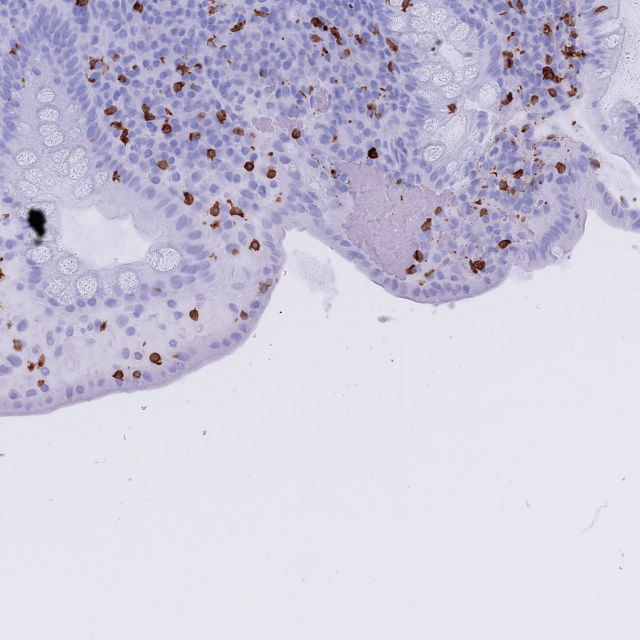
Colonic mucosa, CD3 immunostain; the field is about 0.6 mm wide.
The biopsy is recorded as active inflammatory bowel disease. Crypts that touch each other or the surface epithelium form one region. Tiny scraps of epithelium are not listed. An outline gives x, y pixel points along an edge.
Epithelium:
42,2 0,46 0,202 34,301 68,317 210,283 209,236 125,160 90,89 75,13; excluding 64,213 102,205 117,206 118,209 109,215 111,219 130,219 137,232 144,236 155,234 157,238 142,260 97,267 87,258 62,246
365,0 409,99 409,162 434,190 448,190 480,159 493,116 511,98 504,47 466,0
577,0 594,127 639,176 639,97 623,90 634,80 639,44 626,14 634,0
639,208 613,194 600,177 603,163 599,155 589,148 555,164 550,195 540,209 547,219 529,241 503,247 483,267 467,269 456,263 448,273 411,279 383,272 370,253 327,219 321,191 301,169 290,169 284,197 261,222 261,253 244,282 247,292 243,305 223,329 196,337 172,355 146,366 92,375 58,387 10,389 0,394 0,417 46,415 112,394 158,389 234,352 252,335 271,300 287,259 283,241 292,230 321,240 392,296 438,307 483,295 515,271 527,274 559,263 583,236 589,210 613,228 639,234
Epithelium makes up about 45% of the tissue, in 4 regions, 4 cut by the border.